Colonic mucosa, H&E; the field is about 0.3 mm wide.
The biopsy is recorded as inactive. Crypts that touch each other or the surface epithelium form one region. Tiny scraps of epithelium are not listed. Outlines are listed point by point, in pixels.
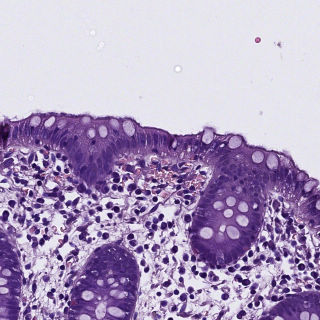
Epithelium makes up about 40% of the tissue, in 4 regions, 4 cut by the border.
Epithelium:
0,122 0,149 57,150 74,173 93,186 132,157 205,165 211,179 189,234 193,251 213,268 234,263 254,244 271,195 286,197 319,239 319,182 288,154 253,145 239,134 213,128 177,134 144,126 130,116 36,112
0,229 0,319 19,319 23,274 20,257 13,242
129,250 113,242 90,256 72,290 66,319 132,318 141,273
319,292 292,295 260,319 319,319